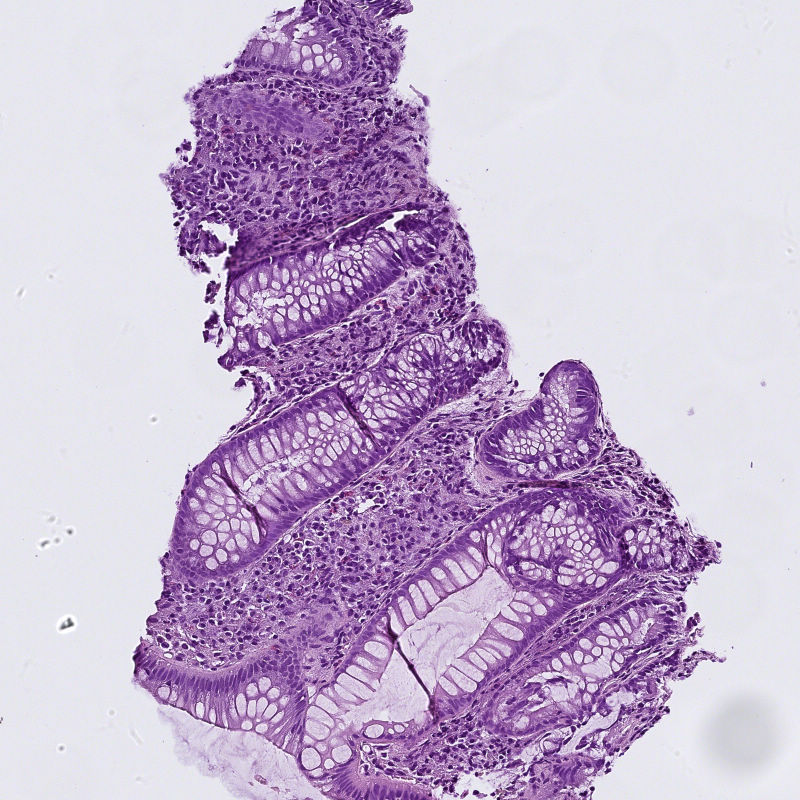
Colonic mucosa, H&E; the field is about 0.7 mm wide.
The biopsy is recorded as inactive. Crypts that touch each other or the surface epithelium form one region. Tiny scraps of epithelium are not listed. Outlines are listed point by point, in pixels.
Epithelium:
(230, 103) (231, 112) (238, 118) (253, 121) (276, 135) (310, 134) (319, 127) (314, 117) (294, 101) (242, 92)
(237, 59) (247, 70) (343, 88) (358, 78) (364, 56) (327, 11) (307, 2) (282, 29) (281, 41) (254, 39)
(348, 0) (350, 3) (362, 7) (372, 15) (380, 16) (385, 19) (397, 14) (406, 13) (409, 8) (408, 0)
(444, 216) (426, 204) (399, 204) (329, 240) (231, 272) (227, 356) (239, 364) (340, 322) (437, 256) (447, 235)
(502, 329) (471, 320) (405, 340) (375, 366) (220, 445) (183, 492) (172, 571) (203, 583) (259, 559) (428, 415) (467, 396) (502, 361)
(582, 363) (555, 365) (537, 398) (483, 438) (479, 457) (491, 473) (517, 483) (542, 482) (582, 469) (597, 456) (599, 393)
(710, 551) (650, 519) (626, 522) (618, 502) (584, 487) (541, 488) (490, 511) (412, 575) (312, 694) (304, 665) (325, 623) (298, 626) (218, 672) (183, 667) (142, 643) (133, 677) (159, 703) (293, 752) (329, 799) (436, 799) (364, 777) (362, 746) (416, 745) (575, 607) (630, 573) (698, 570); excluding (509, 584) (509, 607) (514, 617) (500, 613) (461, 660) (425, 691) (428, 703) (419, 719) (373, 720) (343, 729) (335, 721) (323, 738) (309, 731) (310, 710) (317, 706) (319, 697) (338, 705) (342, 677) (371, 689) (399, 648) (402, 633) (449, 596) (473, 585) (489, 570) (497, 571)
(671, 603) (652, 596) (627, 603) (533, 659) (521, 689) (492, 697) (482, 716) (492, 732) (534, 737) (515, 757) (512, 783) (501, 799) (583, 798) (580, 784) (614, 761) (605, 738) (622, 710) (652, 698) (680, 667) (681, 656) (673, 651) (610, 685) (677, 634) (681, 621)
Epithelium makes up about 50% of the tissue, in 8 regions, 3 cut by the border.